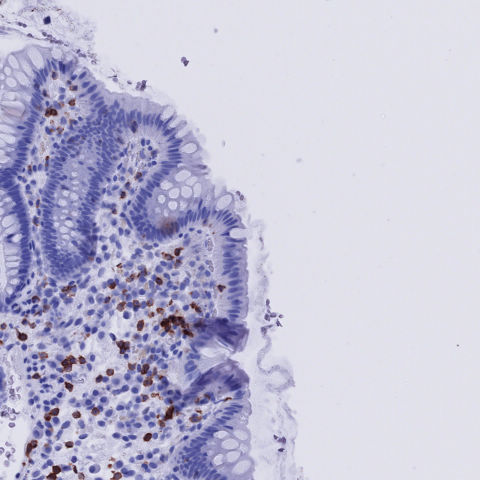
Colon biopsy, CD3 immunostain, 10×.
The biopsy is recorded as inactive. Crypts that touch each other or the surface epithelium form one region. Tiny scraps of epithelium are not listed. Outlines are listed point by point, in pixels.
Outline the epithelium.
0,56 0,313 29,284 33,237 18,180 39,132 48,89 59,81 75,93 81,118 54,152 41,191 48,268 64,280 93,259 98,209 123,148 133,138 152,138 161,162 129,208 135,233 142,241 166,242 191,228 206,229 215,240 217,313 194,328 180,377 185,401 210,403 216,411 175,453 173,464 185,479 255,479 250,382 234,359 249,336 251,224 245,199 212,181 204,149 174,107 110,91 82,55 61,45 32,43
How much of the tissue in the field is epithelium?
About 40%.